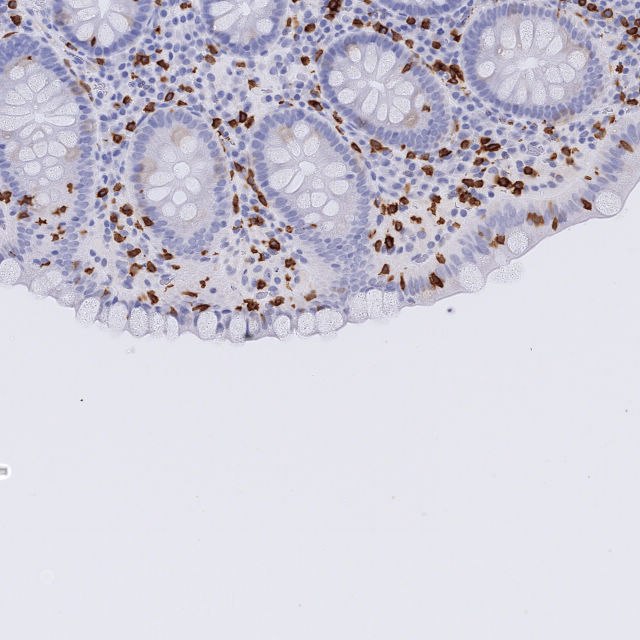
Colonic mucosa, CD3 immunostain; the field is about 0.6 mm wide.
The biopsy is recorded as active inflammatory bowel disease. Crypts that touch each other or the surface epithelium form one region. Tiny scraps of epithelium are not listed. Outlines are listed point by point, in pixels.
Epithelium:
0,42 0,185 13,217 0,235 0,284 50,296 73,308 76,318 135,338 168,335 171,319 178,336 188,332 235,345 293,333 328,335 404,307 431,306 482,289 495,270 513,276 515,265 506,273 503,268 548,237 616,216 639,182 639,118 629,118 566,196 497,204 464,230 448,254 392,273 377,256 377,196 352,145 309,111 276,110 251,134 251,165 264,199 311,259 313,287 291,304 262,309 120,294 85,249 98,169 98,126 87,86 48,43 26,33
55,24 73,45 93,56 110,56 137,41 153,0 108,0 102,15 98,0 51,0
161,110 134,139 129,182 152,235 178,258 200,261 213,251 234,209 227,161 203,120 182,109; excluding 192,138 197,142 197,148 192,155 192,159 194,161 202,160 208,164 208,167 201,173 187,173 179,180 177,189 184,192 187,198 175,207 175,212 172,215 169,215 164,209 174,202 174,195 171,193 160,200 151,199 149,193 156,187 151,179 160,170 159,162 162,158 162,153 169,148 179,148 184,139
200,0 209,33 239,57 251,57 272,45 287,12 286,0
326,51 319,70 324,95 354,126 385,145 430,149 449,133 451,110 432,69 401,44 376,33 357,33
378,0 395,12 414,17 436,17 454,10 465,0
469,27 462,43 466,77 495,108 560,124 600,101 608,81 606,62 572,17 535,2 509,2 487,9; excluding 506,30 510,29 514,32 515,48 519,53 524,51 522,46 523,25 531,25 531,40 536,42 541,39 542,25 544,23 550,24 553,28 552,36 555,39 558,37 561,39 562,48 557,56 563,65 573,70 573,79 559,82 544,81 542,84 545,98 542,101 537,99 527,80 527,74 522,73 519,68 515,68 511,73 507,72 507,64 503,56 506,51 503,44 503,35
Epithelium makes up about 55% of the tissue, in 7 regions, 4 cut by the border.